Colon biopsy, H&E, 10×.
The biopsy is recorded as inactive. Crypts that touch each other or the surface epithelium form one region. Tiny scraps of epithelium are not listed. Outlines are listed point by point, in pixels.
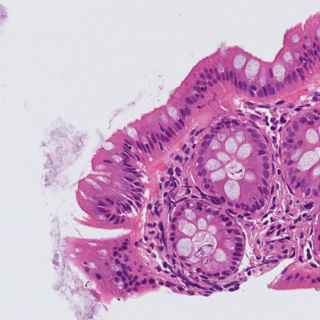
Epithelium:
319,13 288,31 272,60 240,47 204,58 164,105 118,130 96,152 76,199 87,226 122,232 100,239 67,237 62,254 74,259 104,298 128,298 159,286 140,254 140,220 159,166 196,123 214,122 192,160 195,181 207,199 186,199 169,224 168,248 196,281 211,288 238,270 247,242 234,215 252,217 267,207 275,187 269,141 255,123 220,116 231,100 271,102 319,78
318,106 297,116 285,127 281,137 279,157 282,162 283,179 289,189 297,197 311,200 318,206 318,222 314,230 313,247 319,260
266,286 275,291 319,290 319,272 293,262 286,265
Epithelium makes up about 65% of the tissue, in 3 regions, 3 cut by the border.